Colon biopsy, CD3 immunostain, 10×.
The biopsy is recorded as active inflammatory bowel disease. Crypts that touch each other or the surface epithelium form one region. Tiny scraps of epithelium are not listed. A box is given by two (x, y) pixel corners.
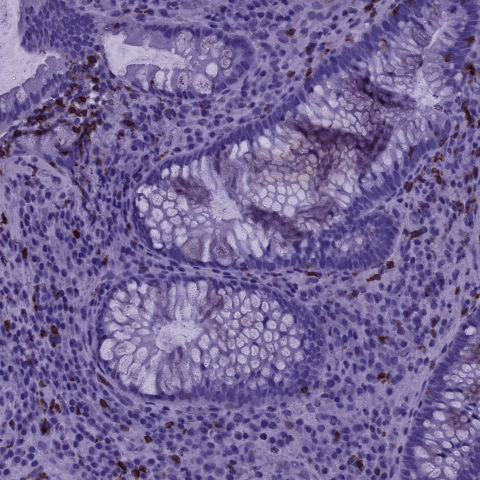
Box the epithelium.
(0, 0)-(257, 137)
(34, 118)-(87, 170)
(129, 0)-(479, 274)
(92, 271)-(329, 407)
(399, 307)-(479, 479)
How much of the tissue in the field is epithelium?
About 50%.